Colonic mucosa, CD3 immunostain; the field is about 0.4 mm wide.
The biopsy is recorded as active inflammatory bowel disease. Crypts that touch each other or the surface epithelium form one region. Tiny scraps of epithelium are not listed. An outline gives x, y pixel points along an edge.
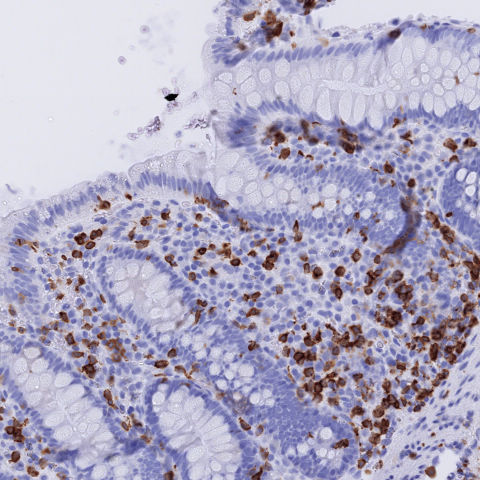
Epithelium:
479,26 408,20 371,40 257,49 243,29 264,5 304,15 316,0 222,0 218,24 204,44 217,142 212,155 179,148 126,172 107,171 0,219 0,387 56,463 76,479 172,479 70,361 13,325 19,316 43,316 35,265 41,239 120,202 170,197 202,205 236,227 356,236 411,271 427,259 428,245 412,204 394,182 352,163 279,159 262,144 260,130 284,114 361,141 408,125 479,135
103,247 95,278 110,308 214,391 168,377 144,390 145,423 182,479 271,479 234,412 307,479 341,479 357,463 361,438 354,428 307,400 286,369 162,256 133,245
457,160 442,184 439,202 452,225 479,253 479,150
Epithelium makes up about 55% of the tissue, in 3 regions, 3 cut by the border.